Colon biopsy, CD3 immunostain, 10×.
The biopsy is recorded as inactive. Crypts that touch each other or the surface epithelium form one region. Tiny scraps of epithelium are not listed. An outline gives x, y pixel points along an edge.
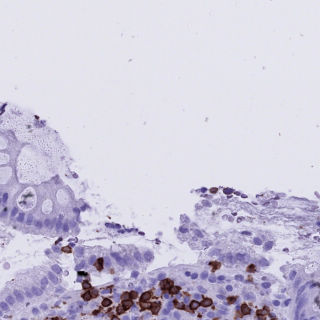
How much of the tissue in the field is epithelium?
About 40%.
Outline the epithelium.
(0, 127) (0, 223) (23, 235) (78, 236) (88, 224) (82, 214) (92, 210) (59, 171) (30, 177) (22, 163) (26, 146) (14, 129)
(158, 250) (134, 243) (79, 245) (72, 251) (53, 245) (44, 251) (41, 264) (20, 271) (0, 290) (0, 319) (12, 318) (41, 300) (65, 295) (68, 287) (64, 278) (69, 276) (69, 269) (63, 265) (63, 258) (71, 255) (76, 274) (89, 280) (142, 273) (153, 263)
(173, 227) (181, 238) (197, 248) (198, 262) (210, 270) (228, 268) (259, 274) (273, 263) (273, 236) (267, 229) (234, 228) (220, 235) (204, 231) (187, 215) (179, 216) (178, 225)
(319, 262) (289, 263) (282, 267) (282, 278) (291, 296) (292, 319) (319, 319)